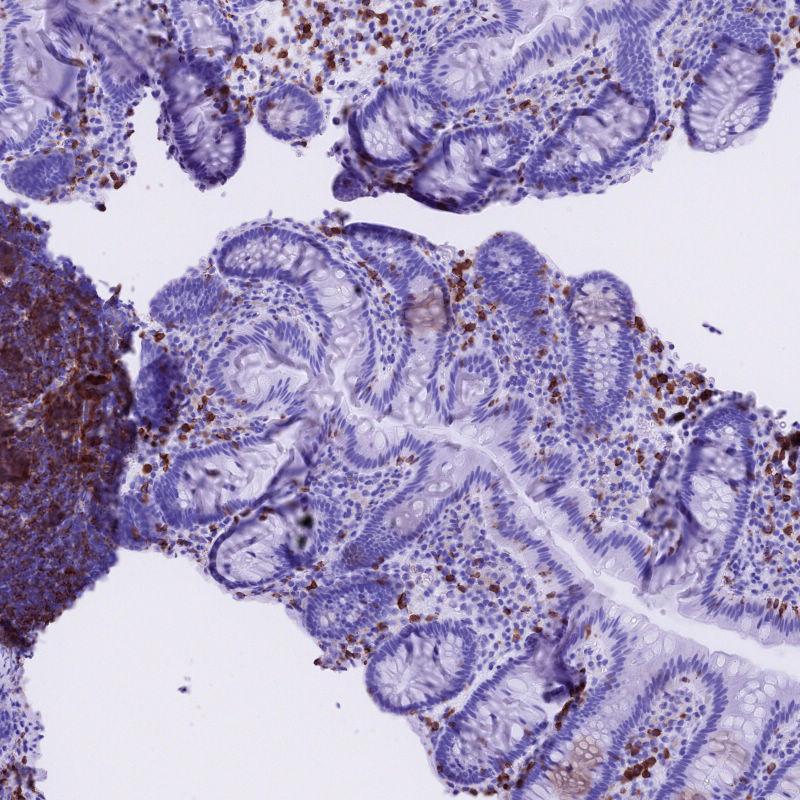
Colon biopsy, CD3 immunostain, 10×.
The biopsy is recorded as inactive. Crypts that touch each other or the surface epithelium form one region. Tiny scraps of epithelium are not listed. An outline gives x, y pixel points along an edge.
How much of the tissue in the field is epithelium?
About 55%.
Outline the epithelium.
1,0 0,161 45,137 67,108 85,54 103,84 107,118 124,127 151,87 151,70 102,28 97,13 111,0
170,0 184,53 169,55 160,69 166,111 188,169 214,187 238,170 245,149 245,132 222,80 240,38 212,0
286,84 262,101 258,113 259,122 264,130 283,142 304,142 321,130 324,112 317,99 307,91
349,123 360,163 401,166 426,154 448,110 468,113 608,38 614,80 569,115 524,174 534,190 578,192 618,168 653,131 660,112 653,33 676,0 489,0 496,20 429,53 415,82 387,86
529,134 519,124 501,123 444,136 415,172 413,196 444,212 469,212 488,186 520,160
752,16 732,19 681,104 682,126 697,150 728,148 760,129 767,112 772,111 776,56 766,31
74,163 65,152 46,153 18,164 6,180 22,195 43,201 71,180
227,242 217,259 223,274 298,287 321,331 314,339 303,325 270,317 212,358 206,374 219,402 246,415 271,411 278,419 262,434 179,455 152,489 164,520 190,529 255,509 328,445 364,471 412,466 412,479 372,513 337,560 336,569 378,567 453,505 479,495 491,535 550,588 549,629 532,635 523,653 483,682 448,722 435,751 439,774 468,786 512,765 550,721 547,707 575,694 569,658 592,642 604,650 605,677 564,714 509,799 603,799 637,726 664,694 684,684 705,699 709,715 655,799 738,799 773,738 799,723 799,683 757,670 733,653 711,652 617,604 583,576 552,533 640,594 674,594 687,619 765,648 799,647 799,611 733,597 721,585 744,535 754,481 756,423 748,406 721,407 694,433 676,495 680,536 660,550 599,521 575,485 575,455 536,446 533,405 501,394 501,377 486,353 462,357 440,378 456,321 449,286 413,235 364,222 346,231 355,252 400,299 401,354 385,380 379,378 368,296 324,245 269,225
353,168 341,171 331,182 331,195 339,202 355,201 360,198 366,190 366,180 364,176
499,232 478,249 474,259 475,283 502,308 531,350 543,350 552,338 546,309 549,268 524,237 512,231
145,340 140,346 134,416 151,428 161,428 174,409 175,385 182,378 182,366 165,346
229,293 218,279 210,276 183,277 171,282 152,299 150,314 167,327 197,325 223,310 229,301
605,271 578,279 563,304 578,405 572,430 583,441 604,431 623,408 633,380 636,305 628,286
126,492 112,507 108,531 125,549 144,551 149,547 154,533 149,511
342,513 335,504 306,495 264,508 215,542 209,553 211,576 228,589 246,589 307,568 336,540
402,587 394,580 333,585 309,597 305,630 322,642 338,642 362,633 389,616
467,624 429,618 404,628 370,659 365,684 371,698 395,715 432,710 469,685 478,660 479,641
799,751 780,765 755,799 799,799